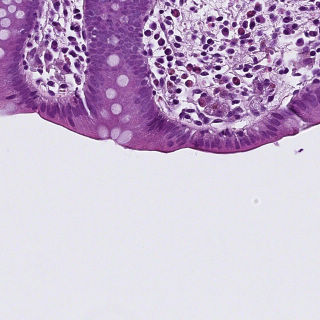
Colonic mucosa, H&E; the field is about 0.3 mm wide.
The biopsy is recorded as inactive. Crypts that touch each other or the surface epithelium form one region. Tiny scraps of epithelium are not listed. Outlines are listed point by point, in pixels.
Epithelium makes up about 45% of the tissue, in 1 region, 1 cut by the border.
Epithelium:
(0, 0) (0, 111) (5, 115) (36, 114) (88, 138) (164, 154) (181, 149) (243, 153) (319, 124) (319, 85) (243, 128) (197, 128) (171, 118) (154, 99) (145, 57) (145, 20) (155, 0) (84, 0) (84, 86) (68, 96) (47, 96) (22, 67) (44, 0)